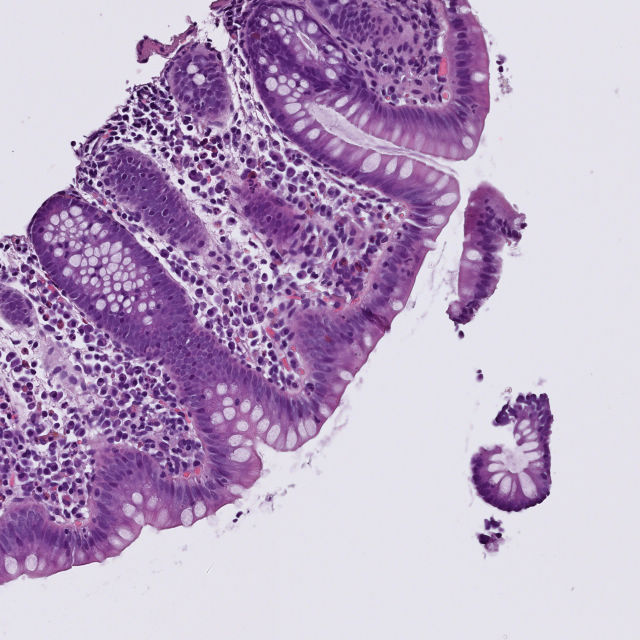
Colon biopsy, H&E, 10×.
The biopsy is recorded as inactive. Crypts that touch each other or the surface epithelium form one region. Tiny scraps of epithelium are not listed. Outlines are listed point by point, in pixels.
Epithelium makes up about 55% of the tissue, in 8 regions, 2 cut by the border.
Epithelium:
(467, 0) (443, 6) (449, 99) (441, 107) (386, 104) (332, 35) (369, 47) (399, 41) (398, 21) (366, 0) (309, 0) (309, 7) (264, 0) (249, 19) (246, 55) (281, 131) (318, 162) (399, 201) (406, 213) (360, 301) (344, 310) (312, 309) (296, 322) (294, 343) (308, 371) (298, 394) (270, 384) (205, 330) (183, 288) (111, 216) (66, 192) (37, 211) (30, 238) (49, 278) (96, 325) (167, 369) (206, 459) (201, 472) (172, 478) (140, 450) (103, 448) (84, 522) (55, 522) (33, 503) (11, 505) (0, 518) (0, 586) (116, 557) (146, 526) (191, 526) (254, 485) (263, 467) (260, 445) (293, 452) (320, 433) (405, 309) (460, 203) (453, 175) (402, 152) (458, 162) (481, 141) (491, 108) (490, 56)
(192, 47) (172, 65) (173, 95) (189, 112) (205, 121) (222, 119) (233, 106) (225, 68) (211, 52)
(116, 148) (104, 163) (105, 184) (159, 236) (189, 254) (204, 253) (211, 241) (208, 230) (157, 164) (132, 148)
(234, 189) (243, 217) (269, 245) (295, 247) (307, 235) (297, 215) (279, 197) (256, 184) (244, 183)
(489, 185) (470, 195) (464, 214) (457, 298) (447, 311) (456, 325) (468, 323) (493, 294) (502, 268) (500, 253) (507, 243) (520, 239) (526, 227) (524, 216)
(0, 284) (0, 316) (14, 329) (25, 332) (34, 325) (33, 308) (19, 291)
(48, 346) (42, 356) (44, 367) (54, 377) (71, 382) (73, 379) (69, 374) (68, 359) (57, 346)
(533, 394) (520, 396) (493, 421) (497, 427) (511, 428) (526, 464) (516, 469) (513, 455) (498, 445) (482, 449) (472, 460) (472, 482) (479, 495) (509, 513) (541, 503) (552, 484) (550, 442) (554, 418) (546, 398)